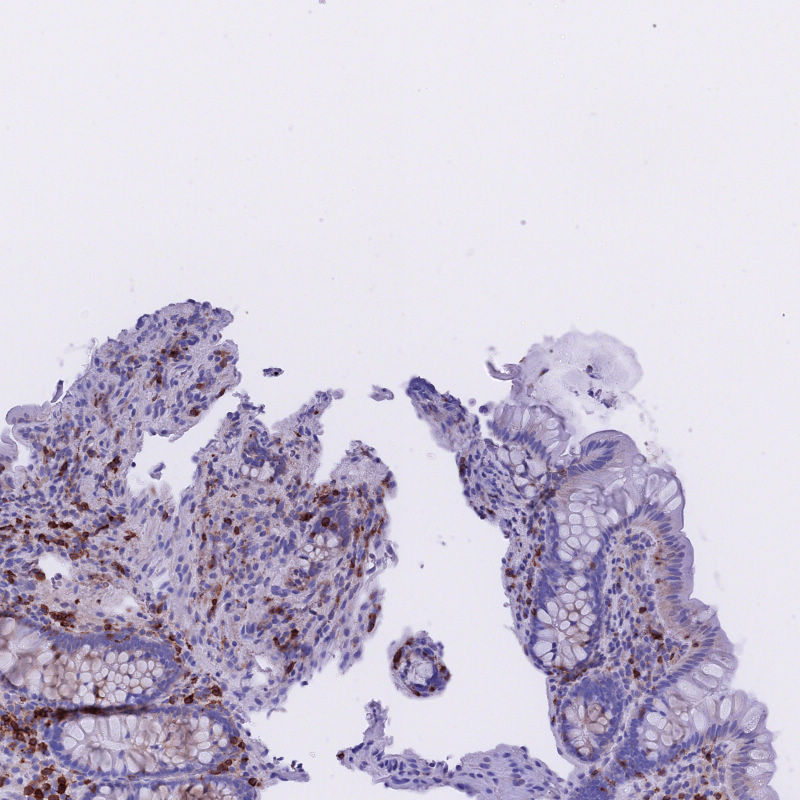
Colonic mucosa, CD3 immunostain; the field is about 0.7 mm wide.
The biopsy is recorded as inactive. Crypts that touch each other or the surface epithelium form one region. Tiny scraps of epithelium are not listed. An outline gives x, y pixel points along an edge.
Epithelium makes up about 35% of the tissue, in 7 regions, 3 cut by the border.
Epithelium:
(40, 405) (35, 403) (19, 404) (6, 413) (4, 420) (7, 426) (0, 437) (0, 478) (14, 467) (19, 458) (19, 447) (12, 433) (13, 427) (20, 423) (35, 421) (42, 412)
(250, 442) (234, 458) (233, 466) (238, 476) (258, 487) (275, 486) (287, 472) (284, 459) (271, 450)
(348, 504) (340, 502) (324, 510) (300, 539) (290, 569) (297, 583) (329, 573) (350, 548) (353, 518)
(481, 405) (489, 418) (484, 443) (515, 493) (547, 506) (549, 559) (533, 594) (526, 646) (534, 664) (566, 676) (595, 664) (608, 615) (607, 553) (618, 533) (635, 527) (655, 539) (657, 613) (691, 644) (635, 712) (610, 765) (568, 799) (615, 799) (627, 783) (716, 742) (734, 748) (728, 780) (736, 799) (780, 799) (770, 784) (777, 754) (768, 708) (731, 688) (734, 646) (717, 611) (692, 596) (694, 549) (683, 530) (686, 496) (677, 475) (652, 465) (628, 435) (615, 430) (574, 441) (565, 414) (551, 402) (514, 397)
(0, 611) (0, 687) (51, 711) (53, 756) (93, 781) (80, 799) (258, 798) (253, 783) (219, 772) (241, 741) (232, 718) (206, 704) (160, 703) (185, 672) (170, 644)
(425, 635) (407, 639) (391, 656) (391, 670) (396, 681) (418, 698) (440, 693) (449, 683) (449, 673) (437, 652) (437, 644)
(609, 675) (589, 678) (574, 687) (557, 708) (558, 733) (563, 746) (587, 764) (594, 764) (606, 753) (625, 713) (624, 689)